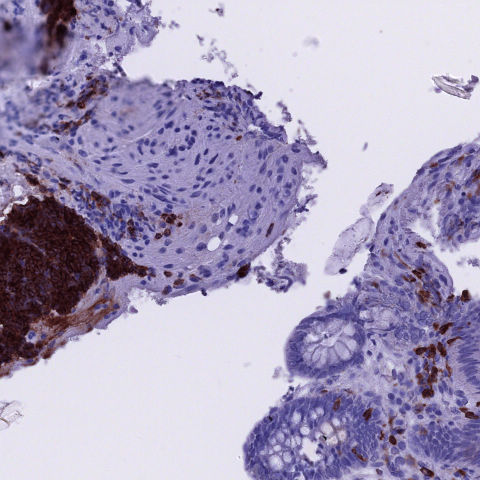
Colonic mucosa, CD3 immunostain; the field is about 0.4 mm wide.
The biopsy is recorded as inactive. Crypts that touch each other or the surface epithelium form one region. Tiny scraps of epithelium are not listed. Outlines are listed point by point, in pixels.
Epithelium:
479,297 463,292 437,309 382,280 368,279 357,285 352,296 312,312 286,343 286,366 302,378 325,378 351,368 352,391 300,397 272,410 243,447 252,479 338,479 365,468 378,454 381,402 372,392 362,391 359,382 370,332 399,348 448,343 454,375 473,404 459,421 416,425 408,444 413,453 434,463 479,469
Epithelium makes up about 20% of the tissue, in 1 region, 1 cut by the border.